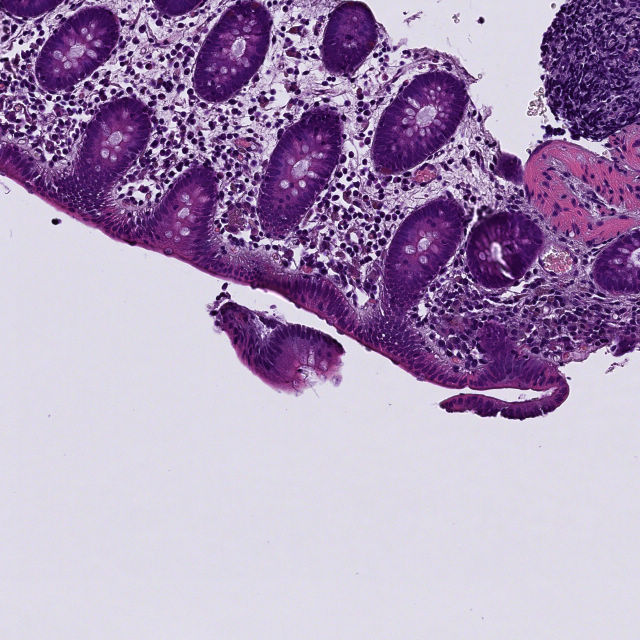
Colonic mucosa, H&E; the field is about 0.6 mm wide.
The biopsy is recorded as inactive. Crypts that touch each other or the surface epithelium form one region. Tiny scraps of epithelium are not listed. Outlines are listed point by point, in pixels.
Epithelium:
(0, 139) (0, 174) (112, 239) (278, 294) (418, 380) (459, 391) (439, 402) (445, 412) (521, 421) (553, 412) (569, 394) (560, 371) (526, 352) (505, 326) (483, 326) (480, 365) (470, 372) (440, 358) (413, 327) (410, 310) (463, 236) (466, 218) (451, 198) (429, 201) (401, 224) (385, 260) (383, 292) (371, 307) (360, 309) (322, 276) (286, 271) (259, 254) (230, 249) (215, 230) (218, 184) (203, 166) (178, 178) (151, 209) (118, 206) (114, 186) (142, 154) (152, 131) (150, 110) (133, 97) (116, 99) (97, 113) (72, 171) (48, 169) (24, 148)
(0, 3) (14, 15) (33, 18) (54, 10) (66, 0) (0, 0)
(108, 9) (89, 7) (78, 12) (48, 40) (36, 63) (37, 77) (45, 88) (70, 89) (110, 57) (120, 28)
(157, 9) (162, 14) (180, 16) (194, 10) (205, 0) (153, 0)
(255, 1) (241, 1) (232, 6) (214, 26) (200, 51) (193, 81) (198, 94) (209, 102) (223, 102) (235, 95) (263, 64) (270, 46) (272, 20) (268, 11)
(330, 107) (305, 113) (279, 139) (270, 157) (258, 212) (273, 234) (283, 235) (301, 221) (338, 164) (344, 128)
(360, 1) (340, 4) (327, 23) (321, 55) (325, 67) (334, 74) (347, 75) (359, 68) (377, 43) (375, 17)
(462, 81) (445, 71) (418, 75) (395, 98) (378, 123) (371, 149) (380, 172) (410, 169) (451, 140) (468, 105)
(520, 213) (498, 213) (473, 230) (467, 244) (467, 261) (481, 284) (493, 289) (512, 286) (541, 254) (544, 232)
(501, 154) (495, 163) (495, 171) (502, 179) (512, 184) (523, 184) (525, 181) (525, 169) (520, 159) (515, 155) (507, 153)
(639, 229) (627, 230) (596, 260) (593, 275) (601, 290) (616, 296) (639, 293)
(221, 310) (219, 326) (240, 360) (265, 382) (285, 392) (298, 391) (307, 385) (311, 375) (327, 376) (341, 364) (344, 348) (324, 332) (301, 324) (282, 324) (264, 334) (250, 310) (237, 304)
Epithelium makes up about 40% of the tissue, in 12 regions, 6 cut by the border.